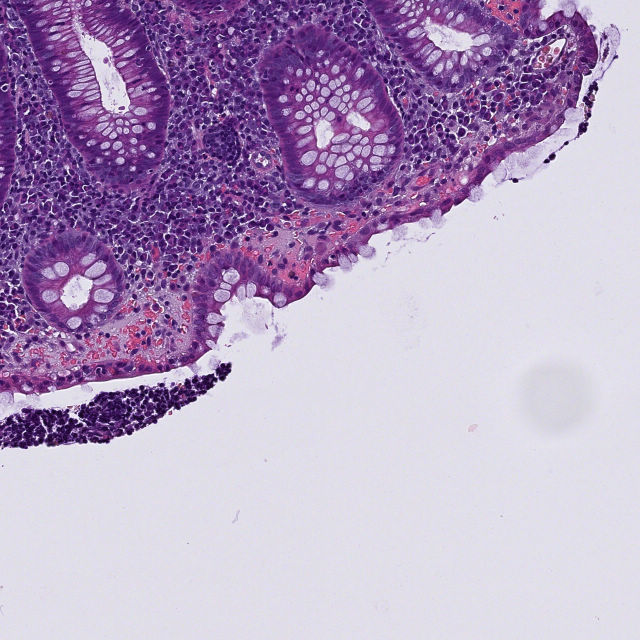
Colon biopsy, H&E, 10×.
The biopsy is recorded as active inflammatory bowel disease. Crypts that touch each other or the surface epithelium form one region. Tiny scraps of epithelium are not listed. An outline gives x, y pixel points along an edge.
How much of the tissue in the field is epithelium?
About 40%.
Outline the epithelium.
565,111 559,109 531,132 494,145 485,152 474,169 459,170 442,193 415,210 385,214 355,230 333,248 321,251 311,270 300,279 294,281 283,279 243,250 231,249 216,253 202,268 193,286 188,341 181,349 151,357 109,359 65,367 60,371 0,375 0,394 44,394 51,389 166,373 176,368 193,365 217,343 225,326 225,316 222,311 226,304 240,293 245,298 263,298 274,309 284,309 301,300 318,283 326,269 344,268 355,263 374,235 423,219 436,220 443,217 453,207 465,201 512,154 525,152 558,131 566,120
0,43 0,211 14,171 17,143 16,111 5,88 7,54
12,0 90,171 113,188 145,185 164,155 171,98 123,0; excluding 78,25 81,25 89,35 102,42 110,50 114,66 125,83 129,100 127,107 122,107 116,112 104,105 95,69 81,43 77,30
174,1 189,11 195,11 203,15 221,16 225,12 235,8 243,0 174,0
210,127 202,139 206,151 221,161 239,160 242,157 244,146 235,125 224,121
306,26 265,56 259,77 289,185 307,202 334,208 369,195 394,173 405,134 381,78 360,53
363,0 399,53 443,92 490,72 517,40 501,17 471,0; excluding 430,35 435,32 441,33 444,29 449,28 457,33 468,34 471,37 473,44 465,50 443,49 430,38
517,0 519,28 527,38 558,33 575,45 574,74 565,100 567,108 576,108 584,78 595,67 599,57 593,29 577,11 569,13 558,10 545,16 542,13 545,0
69,232 43,241 32,252 23,282 53,327 80,336 95,333 117,317 126,285 105,246 88,234; excluding 92,282 92,286 88,291 87,300 79,306 72,305 68,307 62,300 64,288 73,278 86,278